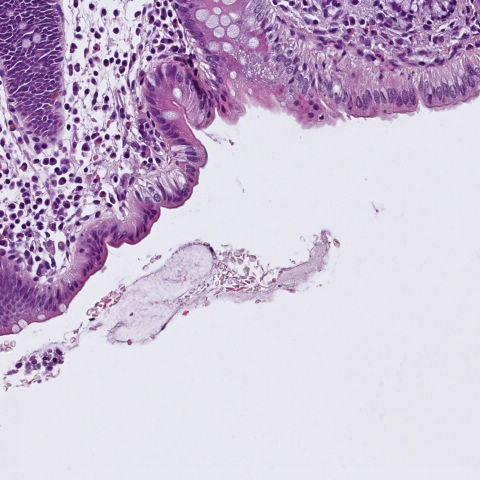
Colonic mucosa, H&E; the field is about 0.4 mm wide.
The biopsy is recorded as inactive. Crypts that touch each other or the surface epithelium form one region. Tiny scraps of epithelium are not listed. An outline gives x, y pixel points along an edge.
Epithelium:
(479, 49) (420, 68) (385, 67) (326, 45) (298, 41) (275, 17) (268, 0) (175, 0) (183, 26) (201, 51) (205, 72) (200, 75) (169, 62) (158, 65) (145, 80) (142, 93) (167, 141) (168, 168) (134, 188) (119, 215) (90, 225) (78, 239) (68, 269) (56, 279) (39, 282) (0, 258) (0, 337) (62, 315) (104, 266) (110, 247) (139, 243) (162, 208) (179, 207) (191, 196) (208, 159) (194, 131) (206, 129) (217, 116) (233, 123) (248, 103) (283, 109) (311, 126) (339, 113) (368, 119) (410, 114) (421, 106) (452, 107) (479, 96)
(0, 0) (0, 75) (8, 100) (30, 133) (55, 144) (65, 125) (63, 0)
(385, 0) (387, 5) (405, 21) (423, 25) (434, 25) (447, 19) (454, 11) (458, 1)
Epithelium makes up about 45% of the tissue, in 3 regions, 3 cut by the border.